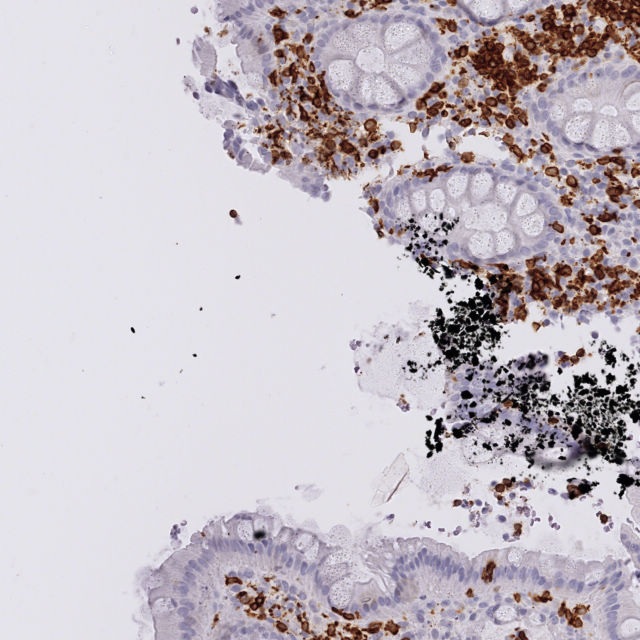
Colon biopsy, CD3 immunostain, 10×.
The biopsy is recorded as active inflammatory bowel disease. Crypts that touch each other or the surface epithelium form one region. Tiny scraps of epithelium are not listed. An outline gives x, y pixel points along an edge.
Epithelium:
(212, 0) (213, 18) (219, 28) (216, 35) (222, 44) (234, 46) (239, 74) (249, 92) (244, 95) (234, 79) (224, 80) (216, 68) (217, 50) (206, 36) (201, 35) (193, 41) (192, 61) (200, 67) (207, 85) (220, 97) (251, 113) (276, 108) (282, 98) (282, 88) (278, 80) (274, 47) (261, 21) (267, 12) (275, 8) (290, 7) (307, 0)
(324, 22) (312, 67) (333, 99) (360, 114) (402, 113) (449, 63) (440, 33) (413, 13) (358, 12)
(449, 0) (451, 5) (469, 22) (484, 29) (493, 29) (507, 23) (521, 22) (552, 3) (560, 1)
(639, 65) (618, 58) (573, 67) (531, 103) (534, 122) (571, 153) (639, 153)
(565, 214) (529, 177) (490, 162) (444, 163) (389, 183) (377, 200) (391, 236) (424, 241) (453, 261) (475, 266) (548, 251) (565, 231)
(639, 459) (625, 463) (620, 480) (631, 506) (618, 531) (626, 558) (576, 559) (519, 545) (470, 557) (429, 536) (377, 534) (372, 525) (353, 540) (341, 523) (327, 532) (288, 524) (267, 506) (210, 520) (145, 578) (153, 639) (204, 639) (216, 577) (228, 568) (301, 582) (347, 621) (391, 617) (422, 596) (512, 590) (588, 603) (607, 639) (639, 639)
(213, 639) (291, 639) (272, 625) (243, 613) (232, 613) (217, 627)
(464, 639) (584, 639) (560, 610) (511, 599) (478, 611) (471, 618)
Epithelium makes up about 45% of the tissue, in 8 regions, 6 cut by the border.